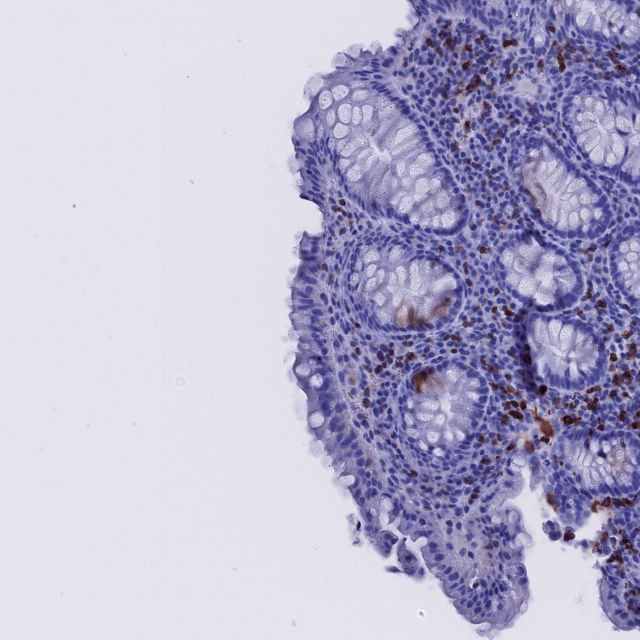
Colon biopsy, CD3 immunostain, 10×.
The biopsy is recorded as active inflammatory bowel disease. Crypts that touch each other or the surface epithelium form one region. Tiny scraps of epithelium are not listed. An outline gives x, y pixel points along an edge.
Epithelium:
639,6 633,0 586,0 595,4 597,14 579,25 583,0 408,0 410,27 396,31 396,42 373,50 352,45 340,54 334,70 310,95 308,109 294,121 291,141 300,196 318,208 323,228 331,220 327,187 336,180 372,215 426,234 459,233 470,218 467,199 391,80 406,38 443,16 471,17 489,27 517,16 534,55 561,47 574,33 636,54; excluding 358,156 362,151 368,149 370,147 370,139 372,138 377,147 381,151 387,150 389,152 392,160 389,162 376,159 373,161 371,166 368,167 366,159 365,158 359,159
580,84 562,106 569,137 590,166 639,187 639,89
304,231 297,237 300,263 290,285 289,319 297,340 292,372 306,396 307,429 314,442 322,444 331,460 335,482 350,494 364,530 385,552 395,549 404,571 420,578 422,565 406,540 425,538 427,543 420,548 425,564 456,611 472,624 505,628 519,615 528,595 524,558 533,537 520,509 509,503 524,488 522,471 529,471 530,489 540,487 543,498 562,521 582,526 603,496 625,495 639,487 639,440 626,431 567,431 556,441 549,467 541,464 531,446 511,448 500,482 463,521 463,528 479,550 479,562 461,562 449,549 438,523 392,491 374,454 348,419 328,345 321,240 317,234
357,239 342,284 363,324 382,333 426,333 454,320 466,285 441,256 384,230
516,233 496,250 494,268 502,287 527,308 515,333 527,372 564,390 584,389 606,371 606,346 585,323 558,313 580,299 583,272 572,255 536,232
515,140 508,170 535,220 564,239 601,235 611,224 612,209 596,183 547,138
636,221 618,230 611,244 609,265 618,290 639,315 639,222
456,358 423,366 411,376 398,401 406,447 421,464 437,472 467,459 488,401 484,377
600,563 597,566 601,574 598,582 598,594 604,616 620,631 638,630 639,617 624,605 623,580 615,573 610,564
Epithelium makes up about 55% of the tissue, in 9 regions, 5 cut by the border.